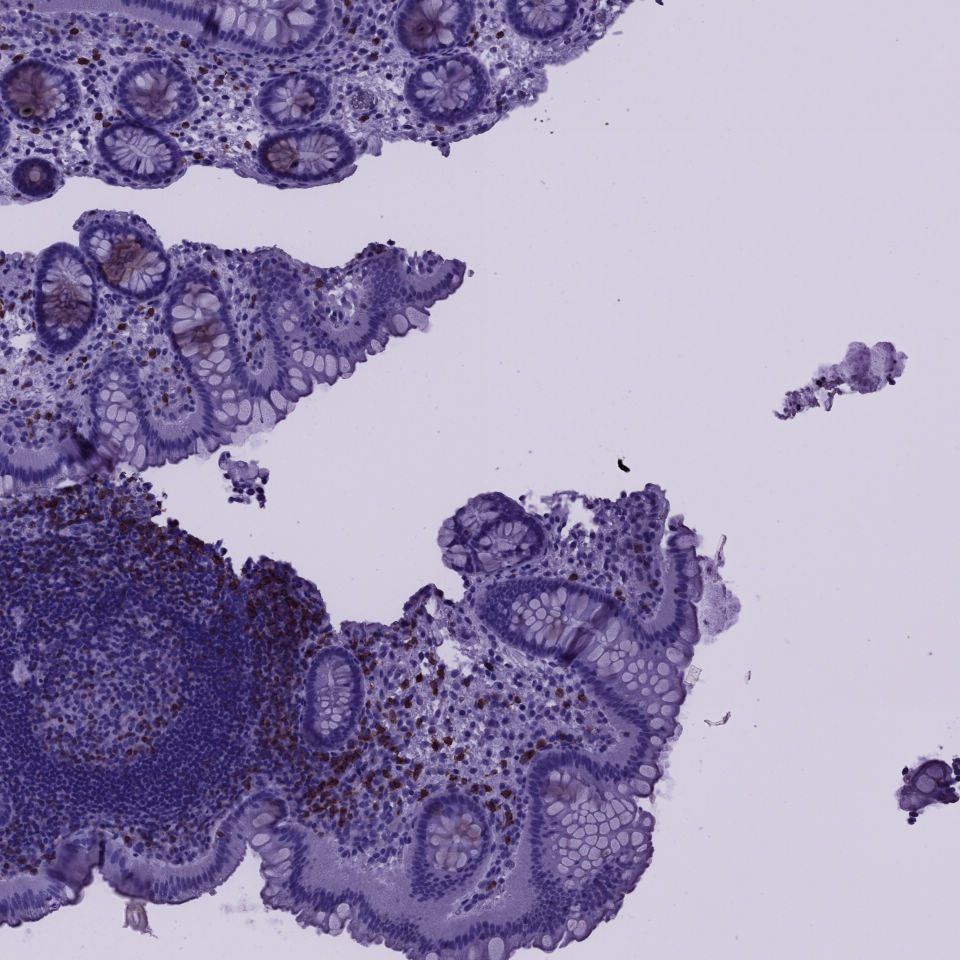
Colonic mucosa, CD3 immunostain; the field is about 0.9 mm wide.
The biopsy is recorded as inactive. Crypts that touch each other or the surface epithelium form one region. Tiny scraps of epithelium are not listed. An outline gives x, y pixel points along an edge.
Epithelium:
(5, 72) (0, 80) (1, 97) (9, 111) (25, 123) (52, 128) (72, 118) (80, 107) (79, 87) (64, 69) (29, 59)
(0, 0) (0, 12) (124, 15) (188, 34) (204, 48) (277, 59) (312, 49) (329, 28) (332, 0)
(165, 59) (141, 61) (118, 78) (116, 96) (127, 125) (105, 127) (96, 138) (101, 157) (127, 181) (160, 185) (181, 165) (181, 150) (162, 130) (187, 119) (197, 99) (189, 77)
(291, 71) (274, 79) (259, 95) (261, 114) (278, 129) (261, 143) (259, 166) (277, 180) (319, 185) (348, 169) (355, 159) (355, 146) (337, 127) (311, 126) (328, 112) (331, 92) (318, 77)
(398, 13) (395, 35) (400, 46) (414, 56) (462, 44) (475, 8) (469, 0) (408, 0)
(485, 67) (465, 53) (426, 63) (407, 79) (405, 97) (423, 120) (437, 125) (468, 121) (480, 112) (490, 90)
(505, 0) (508, 20) (523, 38) (556, 38) (571, 27) (577, 14) (577, 0)
(466, 263) (450, 259) (419, 274) (399, 251) (383, 249) (363, 263) (354, 315) (346, 327) (335, 329) (315, 315) (287, 256) (264, 252) (251, 279) (267, 348) (260, 372) (245, 359) (219, 277) (200, 267) (188, 269) (164, 305) (161, 324) (195, 392) (196, 411) (180, 423) (158, 420) (135, 359) (108, 352) (88, 378) (86, 434) (40, 450) (0, 441) (0, 501) (63, 480) (122, 469) (143, 473) (211, 457) (241, 437) (276, 428) (319, 386) (352, 377) (393, 340) (422, 329) (430, 311) (463, 287)
(33, 157) (23, 161) (14, 170) (12, 182) (23, 194) (32, 199) (41, 199) (54, 193) (58, 188) (59, 172) (50, 162)
(152, 237) (125, 220) (107, 216) (85, 230) (79, 247) (59, 243) (43, 253) (35, 277) (34, 311) (38, 336) (48, 352) (65, 355) (85, 340) (96, 322) (99, 281) (138, 301) (165, 290) (172, 263)
(547, 534) (512, 501) (489, 493) (458, 509) (443, 524) (438, 544) (445, 565) (455, 572) (492, 575) (536, 560) (543, 554)
(701, 537) (681, 515) (668, 524) (665, 594) (651, 619) (562, 577) (507, 579) (478, 597) (475, 615) (517, 651) (572, 670) (618, 733) (605, 752) (559, 750) (536, 760) (527, 775) (516, 866) (506, 892) (485, 908) (453, 916) (482, 878) (494, 839) (486, 809) (470, 796) (448, 791) (430, 799) (404, 859) (371, 868) (341, 860) (333, 842) (292, 824) (285, 801) (263, 789) (220, 824) (207, 856) (189, 865) (143, 861) (98, 830) (64, 841) (36, 876) (0, 880) (0, 929) (79, 905) (97, 877) (130, 902) (184, 904) (224, 885) (251, 853) (259, 860) (265, 906) (303, 928) (347, 934) (406, 959) (512, 959) (522, 950) (552, 954) (585, 942) (619, 913) (655, 854) (657, 819) (644, 802) (664, 778) (702, 637)
(340, 647) (318, 654) (305, 682) (303, 731) (319, 748) (342, 745) (355, 730) (363, 706) (361, 671)
Epithelium makes up about 40% of the tissue, in 13 regions, 6 cut by the border.